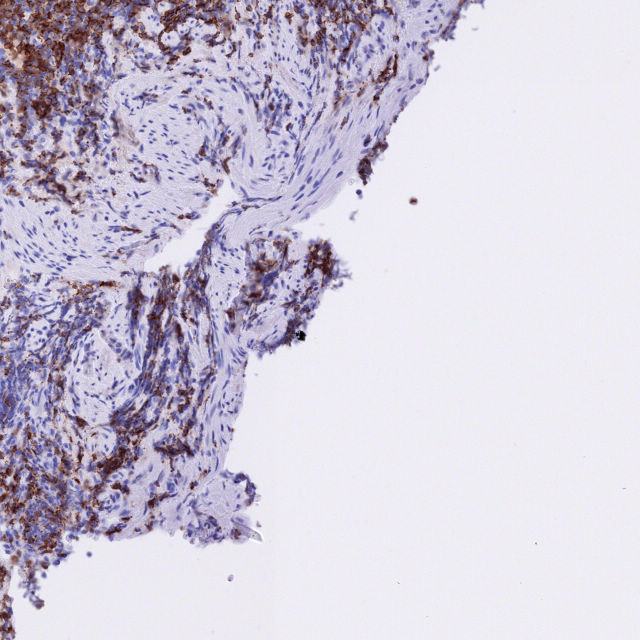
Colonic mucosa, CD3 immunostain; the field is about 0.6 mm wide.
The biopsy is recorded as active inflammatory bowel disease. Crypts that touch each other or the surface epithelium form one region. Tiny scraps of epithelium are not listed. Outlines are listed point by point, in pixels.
There is no epithelium in this field.